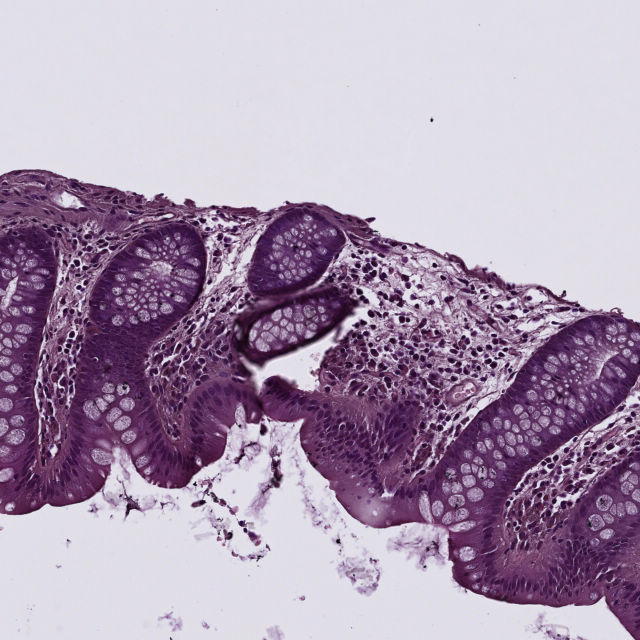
Colon biopsy, H&E, 10×.
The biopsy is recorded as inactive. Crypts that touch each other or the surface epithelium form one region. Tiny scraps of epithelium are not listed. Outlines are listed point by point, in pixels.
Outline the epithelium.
0,238 1,514 21,516 93,497 117,452 149,483 179,489 222,456 239,421 299,423 307,459 357,521 376,529 439,527 448,536 454,578 473,594 553,608 603,601 639,639 639,451 593,486 540,551 516,555 504,533 505,505 522,477 630,395 639,376 639,323 619,313 595,314 553,336 439,464 411,481 398,477 398,466 414,444 423,411 413,396 370,402 305,391 279,376 263,383 214,380 190,396 182,431 173,439 153,399 146,359 199,301 208,256 194,228 168,223 131,242 96,282 67,438 43,467 35,383 59,263 49,236 36,226
317,206 289,210 257,244 247,284 268,303 241,314 228,332 232,349 251,364 263,366 324,339 352,312 352,299 336,287 291,296 317,282 345,243 341,224
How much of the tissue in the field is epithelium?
About 55%.